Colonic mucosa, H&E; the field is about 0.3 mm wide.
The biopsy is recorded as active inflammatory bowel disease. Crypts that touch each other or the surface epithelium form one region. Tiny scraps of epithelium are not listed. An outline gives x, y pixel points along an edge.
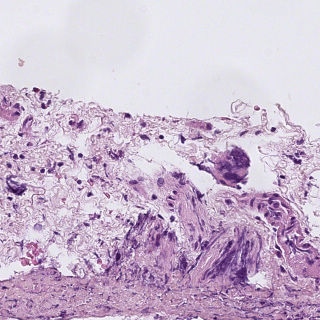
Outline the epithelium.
There is no epithelium in this field.